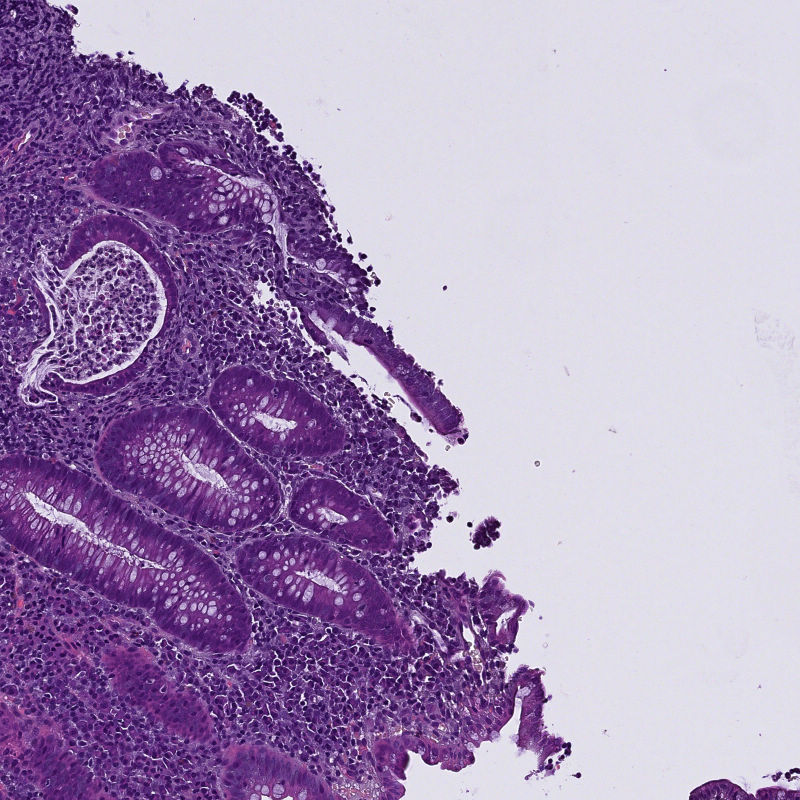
Colon biopsy, H&E, 10×.
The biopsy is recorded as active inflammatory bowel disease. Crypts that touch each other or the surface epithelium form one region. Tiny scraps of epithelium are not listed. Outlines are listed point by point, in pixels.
Epithelium:
127,219 99,215 82,223 75,230 67,252 59,260 58,267 62,271 69,270 100,243 120,243 130,248 149,266 163,289 166,301 164,322 158,333 148,340 138,358 127,368 93,381 75,382 54,372 47,373 43,378 44,382 60,391 72,395 99,397 113,393 132,382 147,368 167,340 179,310 178,285 167,259 149,235
86,176 101,200 144,210 194,233 230,232 246,241 268,237 274,229 276,201 267,184 217,150 177,139 154,154 116,155 98,162
289,228 286,233 288,250 301,261 340,278 356,307 361,310 367,309 369,305 365,294 369,282 366,273 345,249 329,240 302,234
212,387 209,402 237,437 264,453 321,457 343,445 345,428 291,380 234,367
301,309 303,325 317,344 328,346 328,334 336,333 345,341 365,348 400,384 438,433 448,438 460,434 462,415 414,358 398,348 379,326 352,310 323,299
0,461 0,534 14,547 143,609 190,646 245,650 249,612 205,552 58,461 22,454
99,444 96,464 108,482 204,527 239,532 280,508 275,480 198,408 127,414
292,495 289,514 300,526 364,550 383,551 391,545 393,535 382,517 341,484 310,479
238,553 238,571 244,580 274,602 358,630 397,650 411,641 375,579 317,538 272,536 246,545
490,579 478,597 478,608 489,641 495,646 503,647 513,642 527,604 507,591 498,581
0,704 0,742 22,736 38,786 48,799 113,799 52,735 17,720
109,659 107,669 121,699 131,706 150,709 183,738 201,743 210,738 211,723 202,704 190,694 175,692 145,654 121,651
561,741 544,724 546,692 540,676 523,667 512,676 502,695 471,717 462,731 461,744 440,744 408,734 384,739 374,752 376,786 357,799 334,792 296,762 256,745 243,746 231,755 222,786 226,799 401,799 411,752 428,765 459,771 474,761 473,750 490,741 513,717 516,708 520,710 518,742 548,759 559,751
690,795 690,799 799,799 799,789 772,786 752,793 722,778 705,783
Epithelium makes up about 35% of the tissue, in 14 regions, 4 cut by the border.